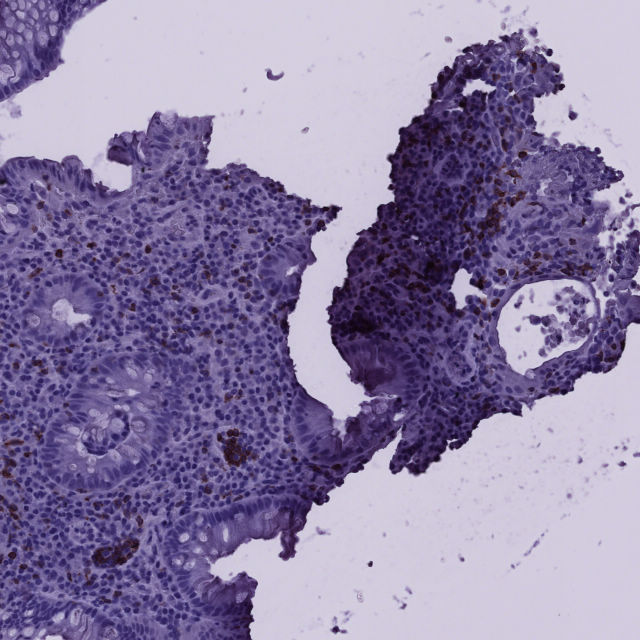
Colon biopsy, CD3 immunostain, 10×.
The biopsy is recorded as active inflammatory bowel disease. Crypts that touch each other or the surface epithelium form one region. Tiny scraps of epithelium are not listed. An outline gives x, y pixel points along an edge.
Epithelium:
(214, 119) (209, 115) (187, 118) (173, 110) (166, 113) (157, 110) (148, 119) (145, 130) (115, 133) (107, 156) (113, 163) (130, 170) (130, 184) (123, 190) (98, 180) (92, 170) (73, 155) (60, 161) (16, 156) (0, 163) (0, 256) (39, 229) (34, 182) (71, 192) (99, 206) (110, 205) (113, 200) (128, 195) (142, 171) (156, 171) (184, 140) (208, 139)
(0, 103) (58, 66) (71, 27) (108, 0) (0, 0)
(303, 237) (277, 246) (262, 261) (259, 276) (270, 295) (288, 298) (298, 294) (302, 277) (312, 261) (310, 244)
(81, 274) (56, 274) (34, 289) (19, 315) (24, 335) (45, 346) (69, 347) (97, 327) (108, 303) (103, 292)
(194, 365) (151, 350) (106, 354) (49, 426) (40, 450) (47, 475) (73, 491) (97, 491) (144, 470) (186, 419)
(409, 352) (394, 341) (374, 337) (350, 339) (338, 347) (351, 367) (349, 379) (363, 389) (368, 400) (360, 404) (356, 415) (346, 419) (341, 432) (324, 403) (305, 390) (297, 394) (292, 409) (294, 431) (311, 462) (350, 460) (369, 451) (405, 421) (421, 400) (425, 384) (423, 370)
(311, 506) (292, 496) (265, 496) (195, 512) (171, 528) (163, 560) (181, 592) (208, 622) (113, 620) (80, 601) (29, 595) (0, 612) (0, 639) (251, 639) (257, 581) (245, 572) (223, 580) (212, 569) (244, 544) (275, 536) (282, 559) (293, 559)
Epithelium makes up about 25% of the tissue, in 7 regions, 3 cut by the border.